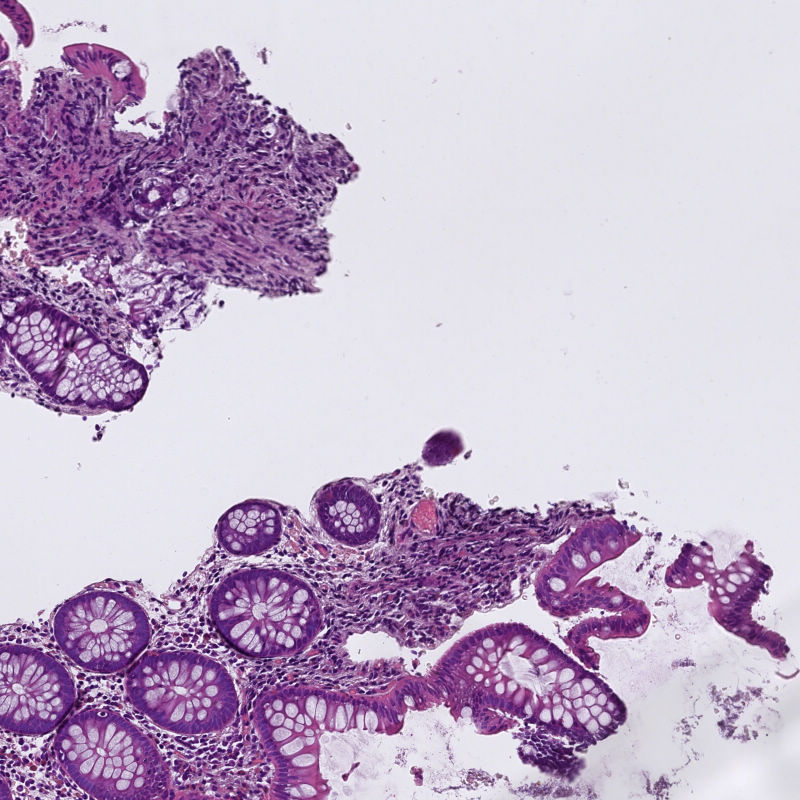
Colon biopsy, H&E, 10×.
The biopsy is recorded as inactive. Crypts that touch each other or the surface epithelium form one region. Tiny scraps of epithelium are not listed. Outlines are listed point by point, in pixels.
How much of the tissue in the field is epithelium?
About 35%.
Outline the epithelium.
0,0 0,11 10,21 16,33 17,42 23,46 31,43 35,30 26,9 17,0
65,49 62,60 73,71 88,78 103,78 123,97 143,96 146,88 138,67 124,53 94,43 77,43
0,296 0,365 10,353 53,401 118,413 144,397 150,380 143,365 41,300
271,503 263,499 249,499 233,506 217,525 220,545 234,556 249,557 260,555 277,544 283,530 283,521
329,484 316,501 318,520 325,532 348,546 369,543 382,525 379,505 360,486 343,481
458,436 448,431 442,431 435,435 424,449 423,458 432,466 438,466 453,459 460,453 463,446
60,608 54,634 62,651 91,672 126,670 129,699 160,727 190,736 223,730 233,720 238,696 221,664 189,650 142,654 152,630 147,614 132,599 97,590 71,598
212,594 213,626 229,647 250,660 303,651 323,624 320,602 307,583 278,569 238,571
640,532 612,518 586,523 536,578 539,604 554,616 573,617 594,609 607,613 582,622 571,633 568,644 579,662 527,626 502,622 462,638 427,674 403,678 386,694 362,696 296,685 261,695 254,723 274,767 269,799 327,799 330,790 320,769 325,733 392,735 403,728 407,713 440,706 458,720 469,719 487,735 511,725 505,714 583,745 612,735 627,709 591,670 600,657 589,638 641,636 651,615 641,601 619,588 585,577 637,543; excluding 509,654 525,659 530,663 531,667 523,675 523,678 529,681 537,680 541,685 542,692 540,694 535,693 532,689 525,684 519,682 515,678 514,672 508,660
686,545 666,571 665,584 686,590 706,583 709,610 725,630 778,659 784,659 790,652 786,640 761,625 752,613 752,607 771,576 770,568 748,552 720,568 715,558 701,547
0,647 1,727 32,737 54,732 60,765 96,799 169,796 170,770 137,726 106,709 75,714 75,685 60,663 37,648